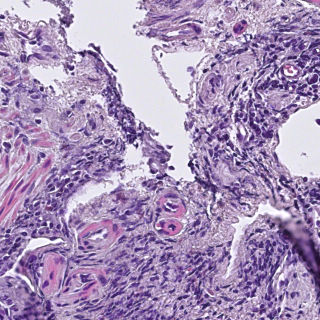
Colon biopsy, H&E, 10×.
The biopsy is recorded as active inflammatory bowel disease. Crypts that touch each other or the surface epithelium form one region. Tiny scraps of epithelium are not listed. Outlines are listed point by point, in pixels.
There is no epithelium in this field.